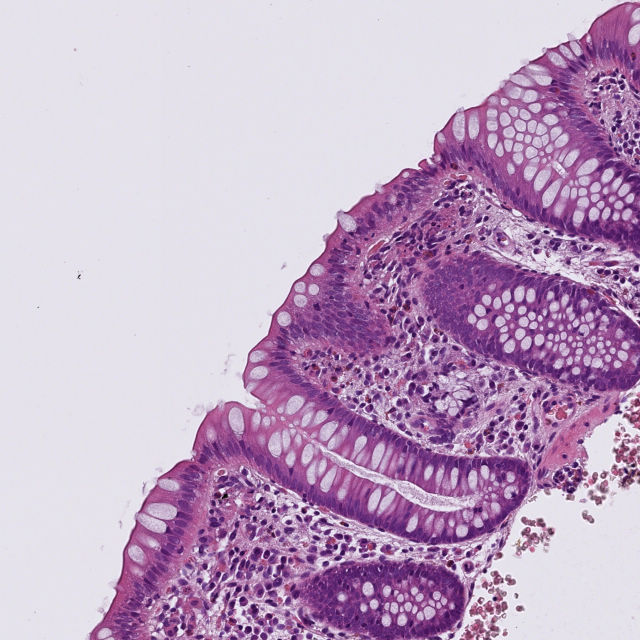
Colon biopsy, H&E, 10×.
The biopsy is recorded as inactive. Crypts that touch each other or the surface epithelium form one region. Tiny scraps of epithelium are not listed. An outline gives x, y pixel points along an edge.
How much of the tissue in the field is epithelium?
About 55%.
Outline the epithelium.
639,2 614,7 582,37 548,49 482,103 455,113 415,176 395,177 343,214 247,357 243,382 258,406 232,401 212,410 190,457 157,480 123,551 116,596 89,639 152,639 156,601 192,547 219,470 248,467 322,509 430,546 476,540 517,512 532,484 525,462 436,453 356,414 300,370 302,350 371,355 387,346 385,322 360,289 362,260 382,237 426,218 452,174 476,177 526,220 639,258 639,170 615,152 586,104 595,70 617,68 639,90; excluding 342,461 346,460 358,467 362,467 397,482 408,482 414,484 424,491 434,495 457,499 461,502 461,504 455,510 435,510 418,505 389,485 377,483 356,475 349,470
427,267 425,309 472,352 600,393 639,381 639,327 592,288 484,252
461,362 446,365 424,379 418,392 425,407 446,418 468,415 481,404 483,382 470,366
294,591 321,622 377,639 430,639 444,634 463,617 467,605 466,591 455,574 442,566 406,560 347,561 305,580